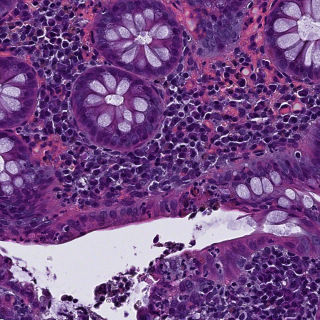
Colonic mucosa, H&E; the field is about 0.3 mm wide.
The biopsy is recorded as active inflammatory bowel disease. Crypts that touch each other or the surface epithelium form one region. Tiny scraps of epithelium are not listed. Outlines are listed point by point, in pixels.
Epithelium makes up about 45% of the tissue, in 5 regions, 5 cut by the border.
Epithelium:
0,57 0,241 57,246 92,232 205,210 240,212 253,223 250,234 154,264 146,274 156,283 138,319 159,317 183,281 224,286 237,280 260,252 319,252 319,123 297,153 254,159 186,191 127,190 112,206 65,211 55,201 49,168 10,131 35,107 36,74 21,59
162,1 110,2 94,17 92,42 109,64 80,77 72,106 83,129 100,145 127,150 146,142 158,129 162,104 143,78 169,73 180,60 184,42 176,12
183,0 195,52 205,60 224,57 240,39 243,27 239,17 250,0
276,0 262,33 269,57 295,77 319,82 319,0
0,253 0,286 23,298 37,311 42,312 45,305 35,288 26,281 16,278 12,271 11,259